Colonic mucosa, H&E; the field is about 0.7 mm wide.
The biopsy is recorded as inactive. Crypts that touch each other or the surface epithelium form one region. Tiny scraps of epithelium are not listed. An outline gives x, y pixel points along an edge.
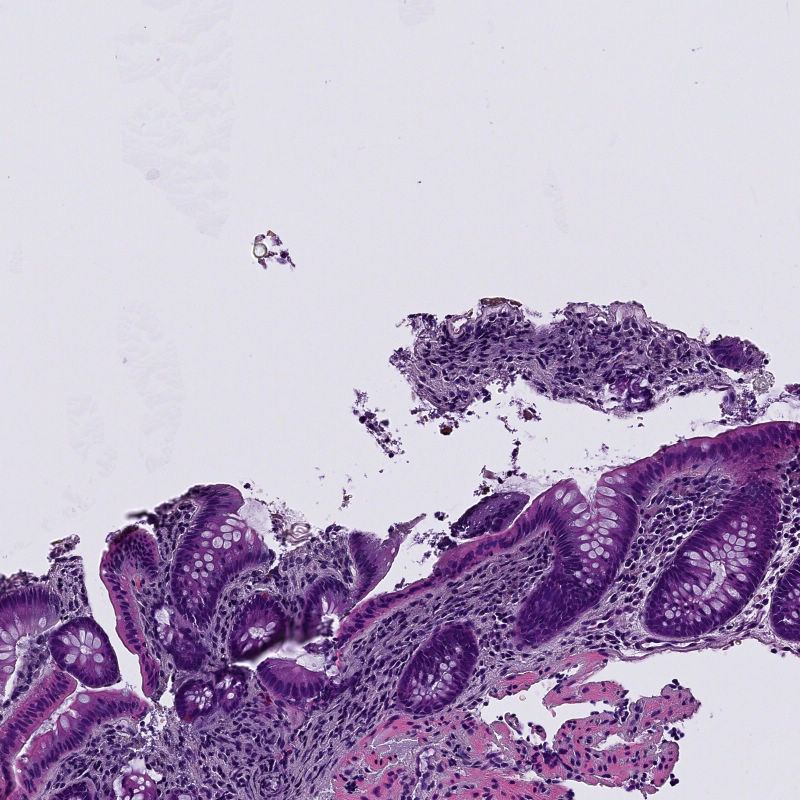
Epithelium makes up about 35% of the tissue, in 11 regions, 6 cut by the border.
Epithelium:
710,345 712,355 719,364 738,372 759,367 764,359 755,347 737,338 720,337
227,484 195,489 199,510 176,553 172,600 150,608 162,650 188,672 199,670 208,651 199,631 208,624 225,588 241,572 263,566 276,555 242,517 241,493
799,422 766,422 663,446 649,457 606,472 590,500 572,477 560,479 533,500 517,492 488,496 450,527 451,535 465,542 443,553 429,576 366,601 362,599 386,575 405,537 426,515 396,523 385,539 355,531 349,541 355,583 350,586 326,575 306,592 299,640 319,634 325,637 321,644 303,647 323,657 323,669 268,657 257,672 282,700 333,701 353,690 363,673 358,662 344,652 385,614 497,554 546,534 554,545 553,569 525,601 515,632 522,648 536,649 600,602 628,554 640,510 657,488 675,475 698,469 729,474 737,488 719,515 678,550 657,580 643,619 651,633 683,640 708,633 734,618 764,578 781,506 774,466 799,450
48,585 33,583 0,596 0,694 16,668 21,641 47,630 64,611 64,599
145,530 131,526 114,537 99,567 115,631 137,657 145,697 103,689 121,671 108,634 95,620 78,617 49,638 52,669 0,732 0,799 35,799 56,765 95,730 117,720 141,719 150,710 147,699 157,702 164,694 164,677 149,653 131,586 136,575 151,581 160,572 157,545
266,592 253,596 233,622 228,648 238,661 254,661 288,639 289,617 277,599
469,628 455,624 435,634 419,650 396,692 397,702 405,713 422,718 434,715 465,691 479,653
799,555 779,581 769,610 776,634 792,643 799,643
121,763 118,768 119,786 109,793 109,799 159,799 157,785 149,774 133,767 128,761
175,708 180,718 190,723 229,714 243,701 247,682 244,678 190,678 178,690
95,799 92,791 82,782 67,787 50,799